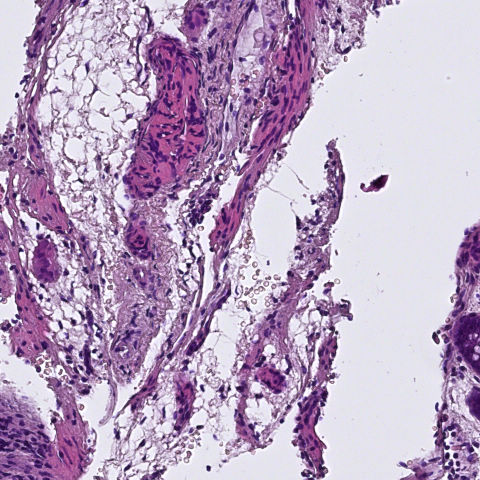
Colonic mucosa, H&E; the field is about 0.4 mm wide.
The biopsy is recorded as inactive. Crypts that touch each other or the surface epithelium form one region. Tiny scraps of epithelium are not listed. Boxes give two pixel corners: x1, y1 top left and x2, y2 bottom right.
Epithelium:
x1=453 y1=314 x2=479 y2=375
Epithelium makes up under 5% of the tissue, in 1 region, 1 cut by the border.